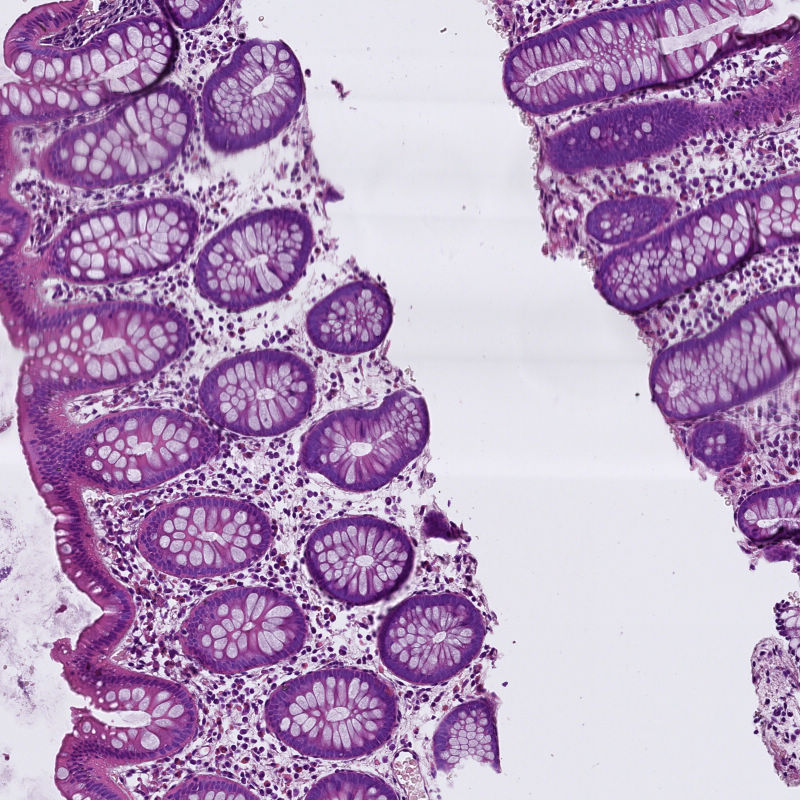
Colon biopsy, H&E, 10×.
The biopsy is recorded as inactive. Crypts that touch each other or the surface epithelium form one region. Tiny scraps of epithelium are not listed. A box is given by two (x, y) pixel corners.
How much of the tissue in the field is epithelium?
About 60%.
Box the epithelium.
(0, 0)-(226, 799)
(201, 39)-(306, 155)
(502, 0)-(799, 176)
(195, 207)-(314, 312)
(585, 171)-(799, 316)
(199, 349)-(317, 438)
(306, 280)-(394, 356)
(649, 285)-(799, 471)
(139, 495)-(274, 579)
(300, 389)-(431, 494)
(736, 480)-(799, 562)
(179, 586)-(309, 675)
(304, 514)-(416, 607)
(377, 593)-(485, 686)
(775, 601)-(799, 665)
(264, 667)-(399, 761)
(432, 698)-(501, 773)
(163, 775)-(261, 799)
(305, 770)-(398, 799)